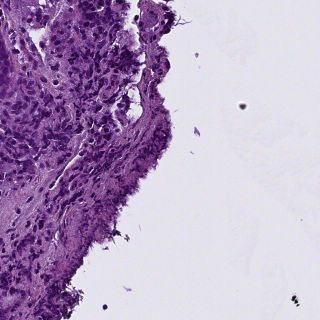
Colon biopsy, H&E, 10×.
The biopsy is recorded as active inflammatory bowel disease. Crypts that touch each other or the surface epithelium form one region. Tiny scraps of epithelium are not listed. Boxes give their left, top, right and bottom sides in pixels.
Epithelium:
left=0, top=22, right=18, bottom=100
Epithelium makes up under 5% of the tissue, in 1 region, 1 cut by the border.